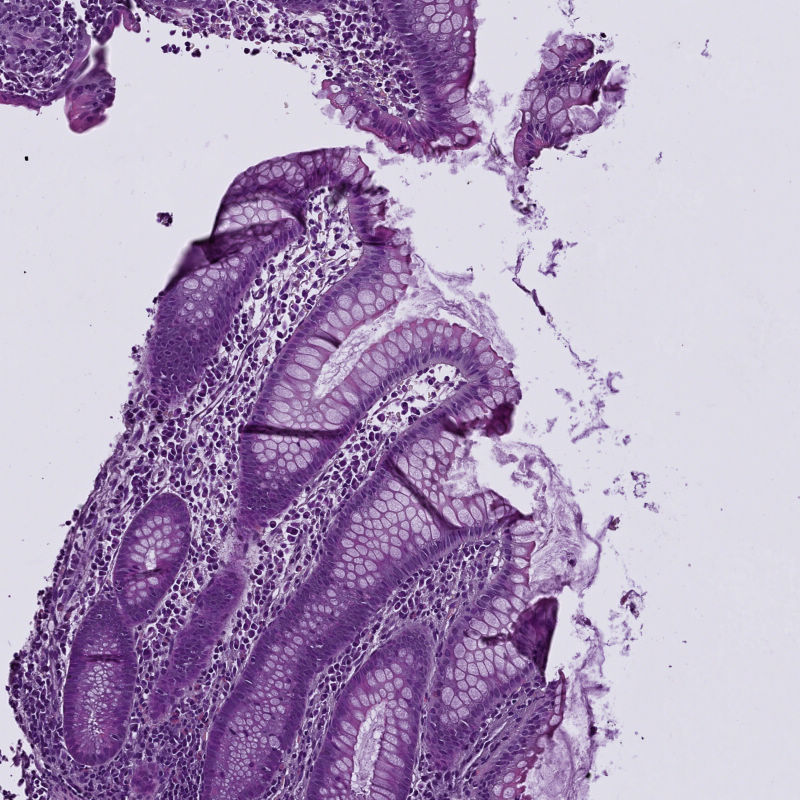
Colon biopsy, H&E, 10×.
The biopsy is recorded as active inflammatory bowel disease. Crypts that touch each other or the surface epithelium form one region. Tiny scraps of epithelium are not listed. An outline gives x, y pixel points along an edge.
Epithelium:
84,20 78,21 74,58 65,70 61,82 41,97 0,92 0,104 39,111 43,107 50,106 54,101 62,99 70,127 95,127 102,124 106,117 106,110 115,98 116,88 101,57 97,59 92,69 88,68 91,61 89,52 92,39
128,7 118,5 111,11 110,15 104,22 100,33 96,37 99,43 102,45 119,26 123,26 126,30 133,33 139,33 141,31 141,25 134,13
147,0 161,6 180,10 189,10 195,7 205,7 208,6 213,0
268,0 276,5 304,13 320,11 329,0
380,0 416,78 420,112 391,115 340,76 322,84 327,109 402,155 430,160 473,146 482,134 470,112 478,0
582,35 552,37 539,72 524,89 528,103 521,108 512,149 514,162 524,172 544,149 558,148 598,130 607,108 597,110 596,104 622,85 611,75 608,61 582,70 596,47
348,146 277,157 241,174 210,236 190,247 159,298 145,369 149,405 162,414 199,382 265,263 303,238 310,195 330,187 346,202 358,261 297,328 240,430 230,559 177,638 150,699 155,716 208,666 243,596 252,539 301,495 368,412 429,367 454,367 465,382 395,440 344,504 317,567 259,639 213,721 201,799 256,799 267,790 294,743 316,676 409,577 461,544 499,532 502,564 461,612 439,658 426,739 435,769 451,769 488,713 545,666 558,619 553,594 559,588 531,576 543,541 536,516 488,488 458,491 450,477 475,432 492,438 510,430 523,395 486,338 458,323 412,317 317,394 323,369 357,330 395,309 414,278 415,250 388,224 388,193
171,493 154,498 133,520 118,553 113,585 75,635 63,691 63,733 79,763 107,762 125,741 138,673 134,628 155,612 191,545 190,512
426,629 419,625 403,629 375,651 345,686 305,799 406,799 418,754 423,694 433,666 434,644
152,764 147,764 139,768 132,779 135,793 144,798 148,797 156,786 158,772
566,679 552,682 523,713 519,729 473,784 473,799 532,799 526,794 530,772 567,715
Epithelium makes up about 50% of the tissue, in 11 regions, 8 cut by the border.